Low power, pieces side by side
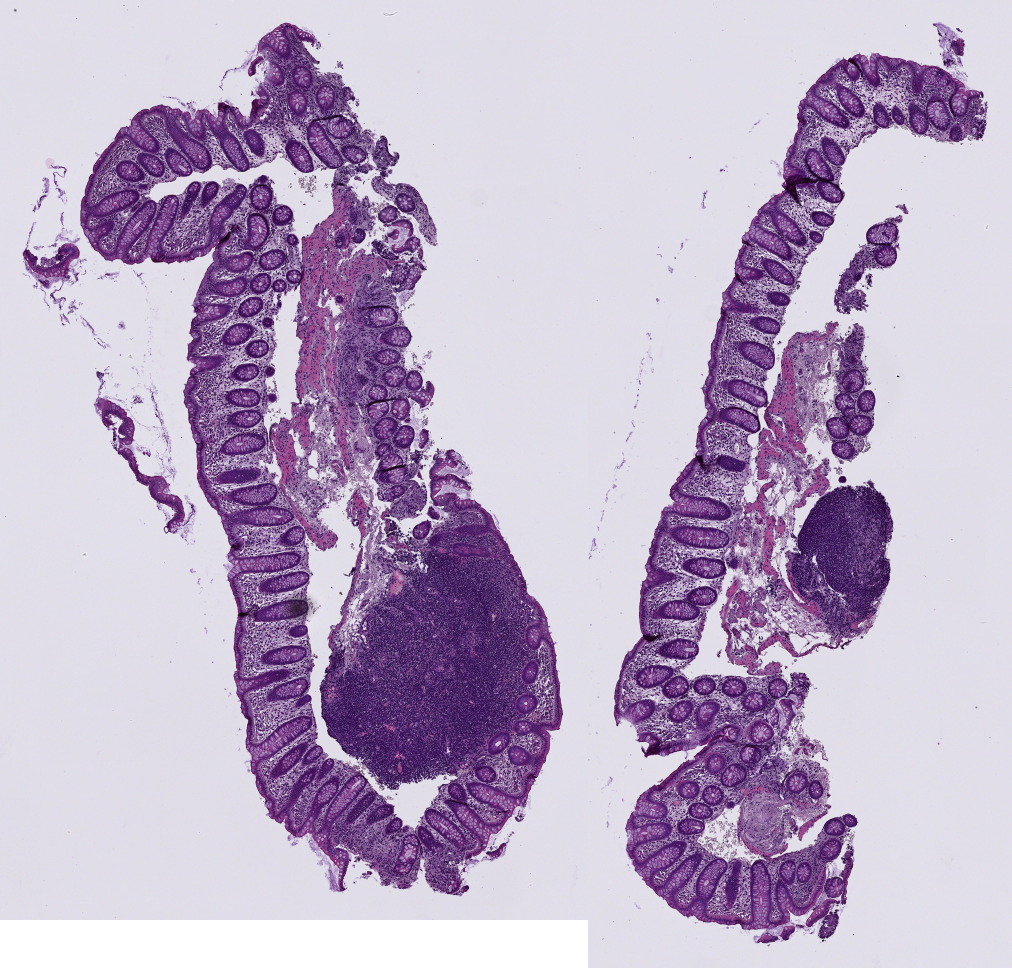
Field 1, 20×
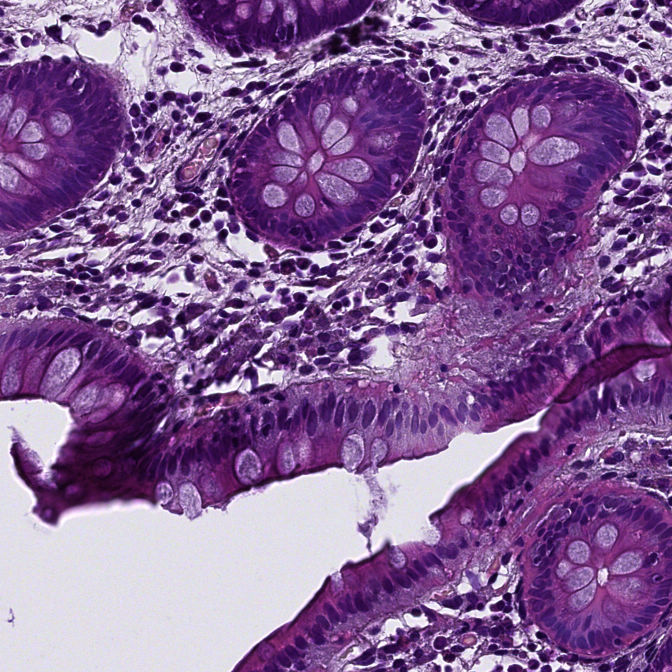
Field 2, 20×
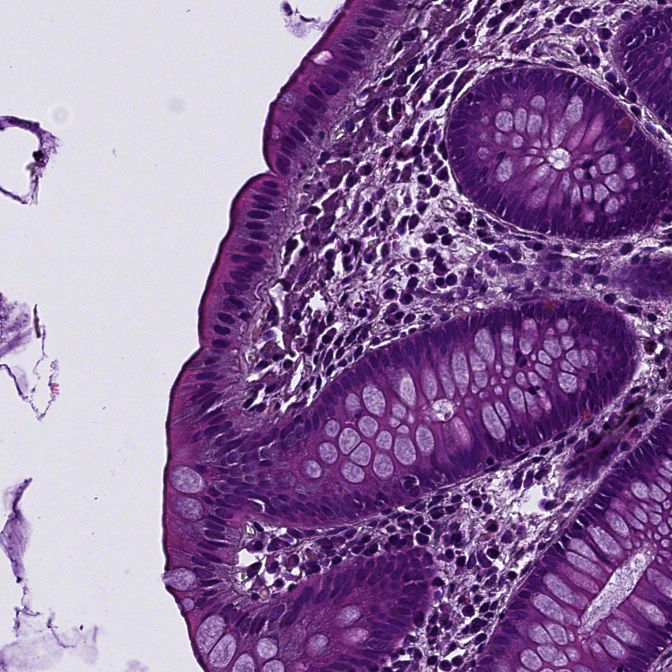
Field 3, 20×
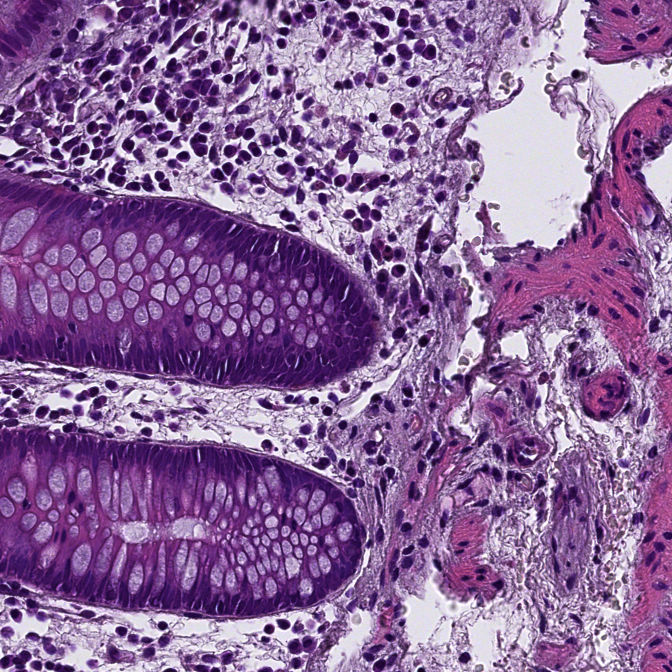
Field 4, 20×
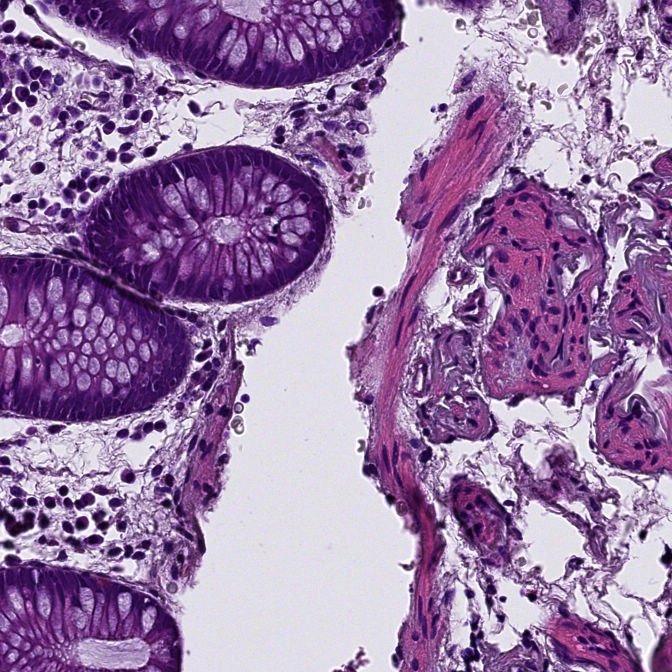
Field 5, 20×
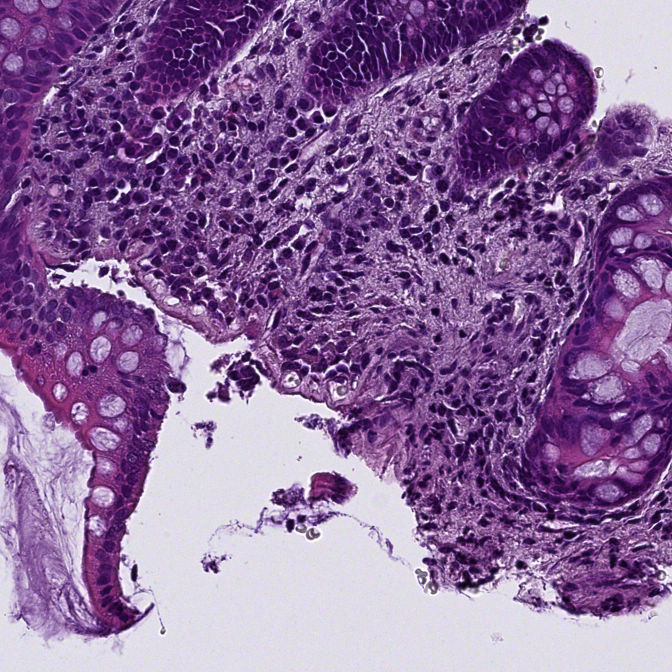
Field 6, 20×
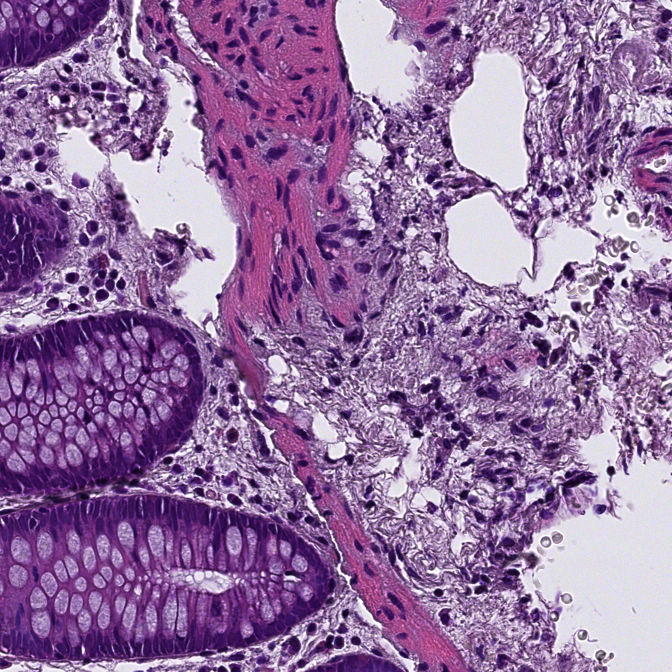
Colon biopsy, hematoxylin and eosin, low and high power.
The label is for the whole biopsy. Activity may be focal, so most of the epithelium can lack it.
No active colitis: no neutrophils within the epithelium.